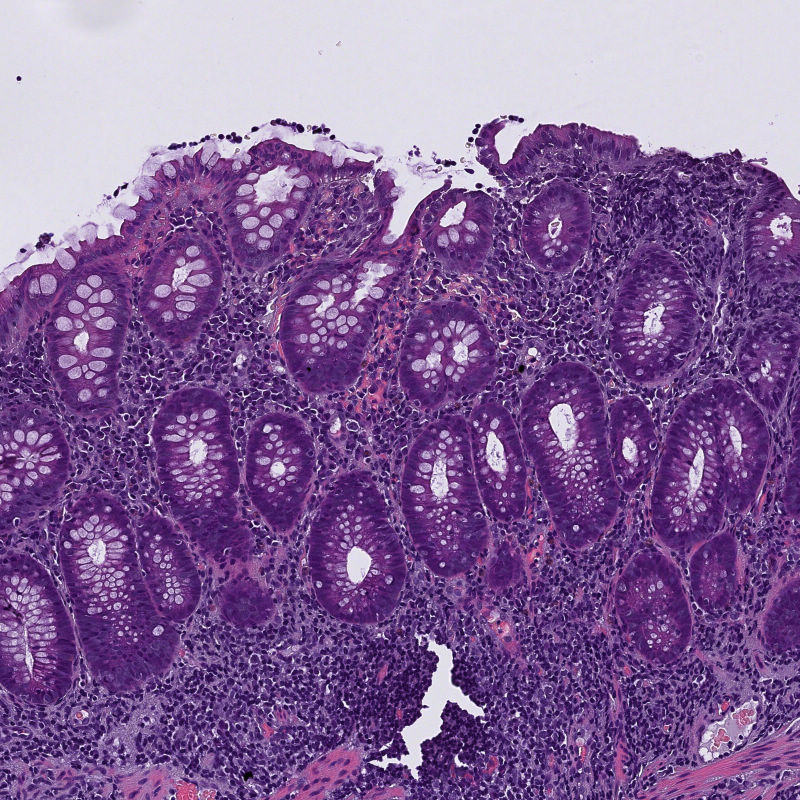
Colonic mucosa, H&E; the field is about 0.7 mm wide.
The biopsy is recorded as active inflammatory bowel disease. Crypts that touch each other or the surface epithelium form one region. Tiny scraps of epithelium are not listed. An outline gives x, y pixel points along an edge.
Epithelium:
476,140 478,160 489,173 503,182 527,177 541,162 557,153 570,153 592,161 602,161 624,171 641,169 648,160 633,137 577,123 542,125 524,137 511,157 504,162 501,161 496,145 496,136 504,129 501,122 488,124
493,204 478,190 440,188 418,205 403,234 396,236 390,222 399,190 391,173 372,162 339,160 278,138 231,157 202,148 144,177 142,187 134,191 136,202 126,208 117,230 112,227 105,237 64,248 53,261 34,265 0,292 0,350 50,307 48,359 63,400 77,413 102,416 119,398 118,370 132,311 128,257 149,220 175,193 207,189 222,210 236,258 255,270 289,249 325,182 371,180 370,238 351,257 318,261 286,298 279,340 289,371 305,390 327,394 351,385 359,375 377,318 405,278 416,242 421,240 451,270 474,273 491,244; excluding 283,170 284,174 280,179 279,184 273,184 270,188 268,197 265,200 260,201 257,193 257,184 261,178 275,169
190,233 167,241 156,253 144,274 138,308 159,337 172,344 183,343 197,333 217,305 224,281 223,269 213,249
555,183 528,206 522,232 524,248 533,261 563,273 578,261 587,247 591,214 585,195 571,185
657,245 642,246 632,258 609,325 616,362 641,384 678,368 698,327 696,290 682,266
749,165 742,175 757,194 743,225 747,272 766,286 798,279 799,200 775,173
453,301 427,305 413,317 405,335 400,379 411,398 426,407 478,391 496,370 497,349 479,314
562,363 525,395 522,439 557,532 579,549 609,528 620,494 635,490 650,475 658,444 644,404 633,398 620,400 607,424 603,392 594,374 579,363; excluding 559,405 568,405 574,420 572,426 568,428 565,433 565,436 568,440 574,441 573,444 567,448 564,448 562,446 561,441 550,421 551,411
730,380 710,381 690,396 668,431 650,514 659,539 677,550 717,531 725,507 746,509 768,464 772,442 763,414
784,314 768,317 750,331 737,356 745,386 772,414 783,403 799,349 799,330
799,383 790,417 794,455 783,492 784,506 791,515 799,519
27,405 0,417 0,533 54,502 69,475 71,454 60,426
89,494 67,516 58,552 90,670 119,693 169,668 175,624 197,607 202,584 167,520 146,514 132,524 115,499
186,388 170,398 152,432 161,491 202,552 241,567 253,547 236,501 241,474 230,412 217,393
271,413 253,426 249,436 246,484 258,511 283,532 302,514 316,453 311,437 297,418
359,470 339,480 311,526 309,574 329,614 369,625 393,612 407,567 375,478; excluding 353,548 358,548 365,552 371,559 368,571 364,573 362,579 357,582 354,582 350,578 348,572 348,555
494,402 430,425 405,462 401,505 429,568 447,578 471,569 489,543 482,500 503,521 520,517 528,500 520,438 507,410
10,555 0,562 0,682 24,702 47,706 73,680 73,625 44,568
235,579 222,595 220,611 223,616 246,628 266,622 274,610 270,596 253,578
507,544 495,551 490,559 487,572 488,580 497,588 508,586 516,581 523,568 521,557
641,555 618,579 614,606 636,650 665,664 686,649 693,620 674,565 660,554
726,533 704,545 690,564 693,594 708,611 733,603 739,592 739,553 735,540
799,577 775,596 765,614 763,635 769,651 780,653 799,647
Epithelium makes up about 45% of the tissue, in 23 regions, 7 cut by the border.